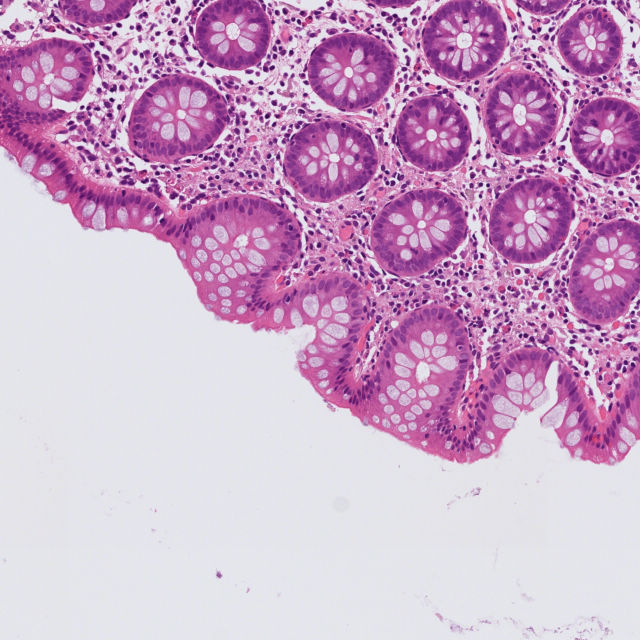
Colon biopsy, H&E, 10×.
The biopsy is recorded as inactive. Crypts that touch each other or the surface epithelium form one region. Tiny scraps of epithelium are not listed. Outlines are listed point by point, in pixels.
Epithelium:
(0, 46) (0, 146) (20, 168) (42, 183) (54, 201) (67, 205) (85, 228) (136, 230) (168, 243) (202, 303) (219, 318) (278, 332) (294, 328) (297, 320) (312, 326) (314, 339) (299, 355) (299, 370) (323, 398) (429, 454) (473, 463) (495, 453) (510, 431) (498, 422) (509, 416) (498, 404) (530, 410) (548, 390) (546, 377) (555, 362) (554, 405) (564, 410) (556, 432) (574, 457) (616, 463) (639, 441) (639, 368) (609, 416) (600, 420) (585, 384) (541, 349) (516, 351) (487, 372) (478, 400) (460, 415) (472, 350) (459, 318) (441, 305) (406, 316) (384, 342) (373, 370) (357, 378) (355, 361) (367, 322) (365, 293) (337, 271) (277, 288) (277, 277) (302, 245) (300, 227) (282, 205) (239, 194) (183, 213) (140, 191) (93, 181) (58, 143) (60, 126) (71, 113) (53, 106) (54, 99) (77, 104) (89, 89) (95, 69) (86, 48) (62, 38)
(60, 8) (69, 20) (98, 27) (126, 17) (139, 0) (60, 0)
(198, 78) (168, 76) (139, 99) (128, 123) (128, 141) (136, 153) (173, 162) (200, 153) (220, 137) (229, 122) (225, 101)
(201, 15) (196, 27) (195, 39) (201, 54) (227, 70) (238, 71) (255, 65) (266, 54) (272, 37) (269, 19) (263, 9) (252, 0) (219, 0)
(343, 121) (307, 125) (285, 154) (289, 182) (311, 200) (327, 203) (363, 188) (377, 170) (379, 157) (371, 137)
(341, 34) (326, 40) (314, 51) (309, 62) (309, 80) (315, 93) (326, 103) (354, 112) (373, 106) (386, 94) (394, 80) (397, 61) (380, 41) (365, 35)
(413, 100) (396, 125) (399, 148) (420, 168) (430, 172) (450, 170) (464, 159) (472, 141) (466, 116) (455, 104) (436, 96)
(484, 0) (451, 1) (430, 18) (423, 31) (425, 56) (446, 78) (463, 82) (482, 76) (504, 54) (506, 25)
(515, 72) (503, 78) (490, 92) (484, 106) (484, 126) (502, 152) (526, 157) (539, 151) (554, 136) (559, 108) (537, 76)
(515, 2) (527, 12) (545, 16) (561, 9) (571, 0) (515, 0)
(603, 9) (577, 13) (563, 26) (558, 38) (558, 48) (565, 61) (577, 73) (588, 77) (608, 72) (623, 50) (621, 31)
(602, 98) (584, 107) (575, 118) (571, 144) (576, 158) (590, 172) (612, 177) (629, 171) (639, 161) (639, 111) (621, 99)
(452, 196) (437, 189) (418, 189) (387, 205) (375, 220) (371, 246) (381, 266) (411, 277) (451, 255) (467, 234) (464, 210)
(550, 178) (528, 178) (517, 183) (497, 201) (491, 212) (490, 241) (511, 261) (540, 262) (559, 248) (569, 232) (573, 204) (566, 191)
(630, 220) (599, 227) (582, 244) (571, 267) (572, 304) (593, 322) (614, 321) (639, 292) (639, 225)
Epithelium makes up about 55% of the tissue, in 15 regions, 7 cut by the border.